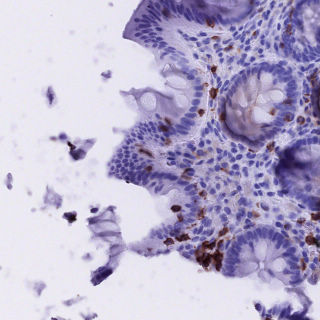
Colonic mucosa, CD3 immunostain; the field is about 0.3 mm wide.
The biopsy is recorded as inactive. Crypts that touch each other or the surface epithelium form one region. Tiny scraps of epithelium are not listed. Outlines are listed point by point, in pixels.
Epithelium:
(263, 0) (141, 0) (133, 11) (123, 36) (153, 56) (163, 89) (147, 85) (131, 91) (137, 118) (122, 131) (122, 139) (106, 164) (106, 174) (110, 179) (141, 187) (154, 198) (165, 198) (170, 215) (152, 227) (142, 240) (129, 245) (122, 236) (120, 217) (113, 205) (93, 213) (86, 221) (90, 237) (106, 245) (104, 263) (90, 274) (93, 286) (116, 271) (126, 252) (147, 259) (162, 256) (203, 215) (203, 196) (197, 183) (170, 169) (162, 159) (167, 149) (197, 131) (208, 98) (204, 73) (181, 43) (179, 34) (185, 30) (240, 26) (256, 13)
(282, 65) (264, 62) (234, 77) (218, 108) (228, 136) (250, 147) (261, 147) (293, 120) (299, 85)
(300, 0) (284, 21) (280, 47) (291, 59) (310, 62) (319, 58) (319, 0)
(238, 235) (225, 254) (223, 277) (255, 278) (262, 284) (283, 289) (285, 300) (268, 307) (260, 300) (252, 304) (264, 319) (314, 319) (302, 256) (291, 238) (271, 225) (260, 225)
(309, 136) (282, 152) (275, 174) (284, 194) (310, 210) (319, 211) (319, 137)
Epithelium makes up about 55% of the tissue, in 5 regions, 4 cut by the border.